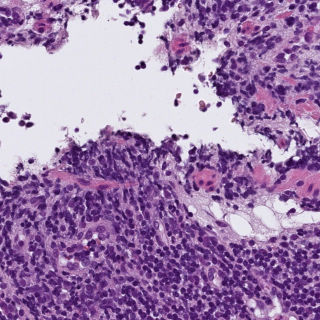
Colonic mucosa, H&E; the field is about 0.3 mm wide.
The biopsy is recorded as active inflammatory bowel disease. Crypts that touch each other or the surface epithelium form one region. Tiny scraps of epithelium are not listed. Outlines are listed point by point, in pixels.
There is no epithelium in this field.